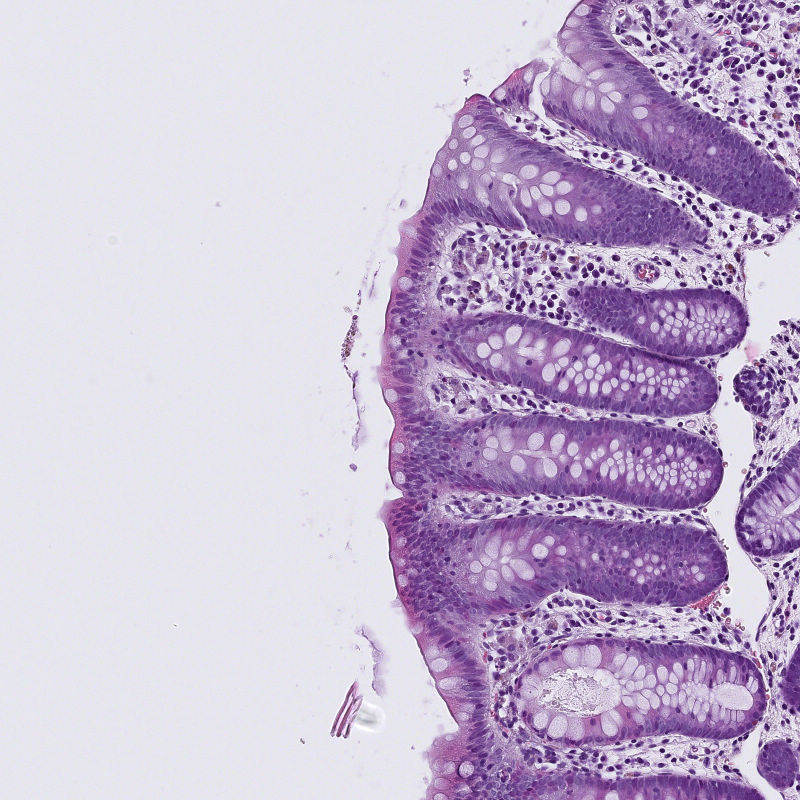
Colonic mucosa, H&E; the field is about 0.7 mm wide.
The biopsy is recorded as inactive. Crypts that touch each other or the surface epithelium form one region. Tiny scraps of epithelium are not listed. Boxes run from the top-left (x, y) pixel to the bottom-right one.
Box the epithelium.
(379, 0) to (799, 799)
(735, 443) to (799, 559)
(513, 636) to (768, 749)
(758, 740) to (799, 790)
(781, 644) to (799, 711)
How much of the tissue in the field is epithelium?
About 60%.